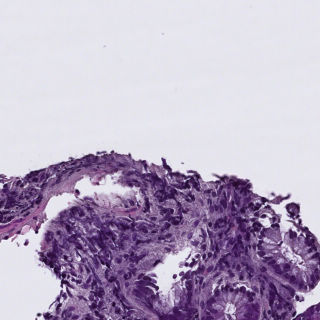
Colon biopsy, H&E, 10×.
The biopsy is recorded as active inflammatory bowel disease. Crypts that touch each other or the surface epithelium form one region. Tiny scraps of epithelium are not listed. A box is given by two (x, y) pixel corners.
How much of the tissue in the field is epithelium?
About 15%.
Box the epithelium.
(256, 222)-(319, 290)
(133, 273)-(194, 319)
(200, 284)-(261, 319)